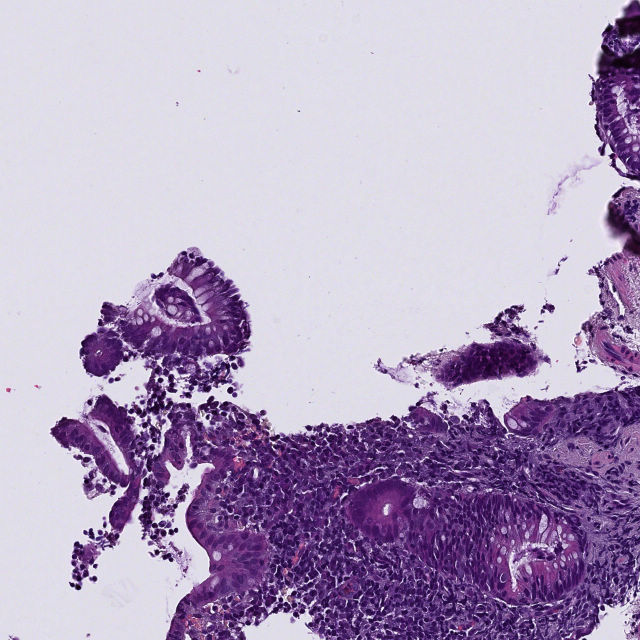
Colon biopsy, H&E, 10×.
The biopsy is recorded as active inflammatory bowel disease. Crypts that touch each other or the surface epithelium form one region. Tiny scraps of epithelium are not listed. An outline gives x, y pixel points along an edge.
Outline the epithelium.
605,68 596,94 598,118 618,157 639,174 639,68
104,312 104,321 128,342 157,355 227,355 241,349 251,333 239,291 210,261 193,254 178,259 170,270 174,280 136,309 110,306
110,329 100,329 88,336 80,351 86,370 98,377 110,373 123,358 123,346
538,361 530,348 516,341 476,344 450,358 436,378 454,388 477,381 523,377 535,369
101,396 89,413 98,423 96,429 87,421 63,418 51,432 65,448 89,455 100,472 123,489 109,513 112,529 121,532 131,520 139,500 143,469 138,460 139,442 132,419 122,407
186,405 181,405 170,415 171,426 164,436 163,448 152,464 156,488 164,488 172,476 168,466 180,470 189,453 195,466 204,464 207,467 186,511 185,521 208,557 208,576 180,601 166,639 188,639 189,624 202,607 220,597 254,588 261,581 267,564 266,545 261,536 250,531 222,531 216,524 214,495 234,468 234,456 230,449 215,448 204,439 201,423
349,504 363,533 384,544 402,540 433,566 511,605 552,602 587,571 589,539 579,519 532,500 388,480
408,417 410,427 416,431 437,435 445,434 448,431 446,423 438,415 425,408 415,409
552,400 529,396 519,400 504,415 503,431 519,439 537,434 554,411 555,404
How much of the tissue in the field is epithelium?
About 30%.